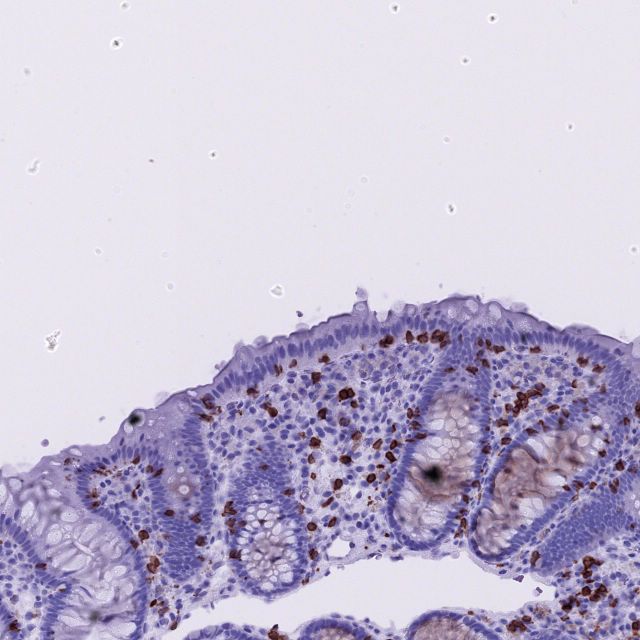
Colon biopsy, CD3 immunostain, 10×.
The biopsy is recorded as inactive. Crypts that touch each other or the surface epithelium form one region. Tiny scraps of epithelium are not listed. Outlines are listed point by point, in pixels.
Epithelium makes up about 60% of the tissue, in 7 regions, 6 cut by the border.
Epithelium:
639,340 622,341 588,324 560,327 519,304 457,293 382,312 363,305 240,344 210,382 137,409 108,442 73,444 27,472 0,471 0,539 20,550 50,592 40,639 144,638 153,593 147,555 128,522 105,503 102,479 123,467 143,471 161,530 163,573 175,585 187,584 209,563 217,481 207,427 221,408 291,370 403,340 431,343 438,353 385,503 394,538 414,553 447,542 481,482 493,437 491,356 565,355 589,377 589,394 525,427 487,478 468,544 486,564 505,562 621,452 639,418
275,441 247,452 232,474 226,506 230,567 242,587 265,599 294,591 308,564 307,518 294,489 293,458
639,462 610,480 557,526 533,555 531,565 539,576 567,571 617,538 639,540
0,594 0,639 26,639 17,615
183,639 267,639 251,635 231,623 208,625 192,631
298,638 378,639 360,625 335,617 322,617 312,620 302,629
406,631 406,639 504,639 475,618 449,609 422,614